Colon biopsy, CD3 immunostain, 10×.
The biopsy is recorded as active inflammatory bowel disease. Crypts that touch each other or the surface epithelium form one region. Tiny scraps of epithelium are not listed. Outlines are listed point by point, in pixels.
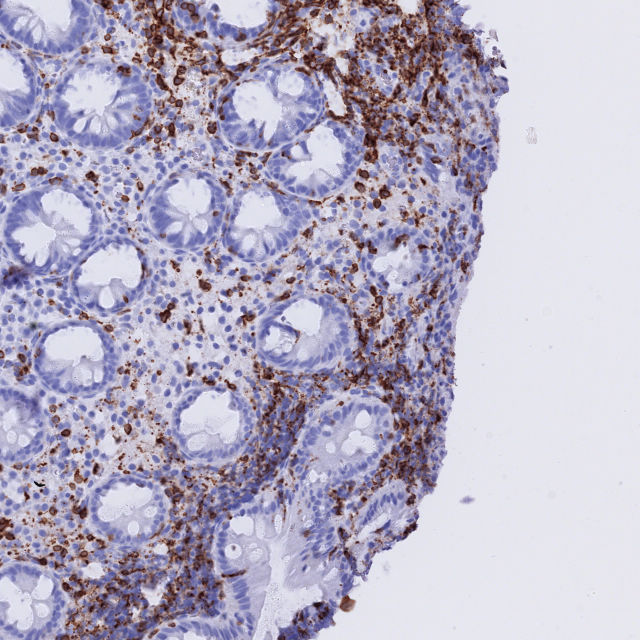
Epithelium:
13,51 10,56 14,65 20,68 24,86 11,90 0,87 0,130 12,129 25,121 39,102 38,74 22,55
0,0 0,27 32,53 52,57 71,54 94,32 92,10 83,0 68,0 69,23 55,24 50,30 28,5
83,57 64,74 54,89 52,110 56,126 81,149 116,150 150,127 154,98 142,72 134,65 109,58; excluding 117,86 110,97 110,102 104,107 101,114 95,108 91,108 88,112 85,107 71,110 70,104 64,99 68,91 77,91 77,87 72,83 76,75 80,80 83,80 92,74 97,76 105,74 105,81
310,70 289,58 257,61 230,85 216,109 222,134 238,149 265,152 272,181 252,182 230,201 206,170 174,173 149,208 159,241 195,251 220,235 245,264 267,262 298,241 314,220 311,203 340,192 365,158 364,134 329,110; excluding 244,196 248,193 253,193 262,200 272,197 273,203 279,212 277,221 273,224 267,224 262,228 241,227 236,223 237,217 241,209 245,207 243,201; excluding 169,188 181,179 186,184 191,179 204,180 205,187 210,191 211,196 206,211 192,216 180,205 174,206 170,202 172,195 168,192; excluding 329,129 331,137 341,146 340,154 342,161 336,164 338,173 334,175 323,168 318,168 307,178 300,180 289,171 290,168 295,164 311,161 313,159 313,153 308,147 308,140 311,134 318,126; excluding 240,87 263,83 273,101 281,106 281,118 268,138 265,136 266,122 253,117 244,120 237,111 238,105 234,99
175,0 177,15 188,33 204,41 230,40 236,44 259,40 269,32 278,14 276,0 266,0 265,17 261,23 239,26 226,21 220,8 214,3 208,4 204,0
24,194 3,229 4,243 24,272 34,278 67,274 79,305 101,316 119,315 145,296 152,275 148,256 127,236 101,240 103,217 71,179 59,175; excluding 135,251 135,258 140,267 135,286 127,286 120,278 112,278 105,284 79,282 85,272 83,265 95,253 108,251 110,248 118,252 122,247 125,250 132,248; excluding 39,222 56,231 56,237 50,242 46,254 47,257 41,265 38,265 35,259 31,259 25,254 22,254 21,250 25,245 14,238 14,234 17,231 26,227 33,227; excluding 42,197 57,189 63,192 62,194 64,197 67,197 70,194 74,195 83,207 90,211 90,215 87,219 87,232 82,234 63,216 54,210 48,213 43,207 41,201
385,224 360,246 359,259 383,290 409,291 432,271 430,245 416,228 403,223; excluding 409,252 403,257 403,260 396,267 390,265 384,271 379,272 373,266 374,261 377,258 385,257 388,253 396,253 402,246
47,328 32,358 33,370 47,389 60,396 90,397 116,381 122,352 106,329 83,319; excluding 100,341 101,356 98,359 95,355 83,354 77,362 73,359 52,358 46,346 50,336 61,330 73,331 77,327 90,329
330,294 302,292 276,304 258,328 260,357 285,371 311,371 337,361 351,346 352,326 345,309; excluding 283,312 293,305 296,307 302,306 305,301 316,304 322,308 320,328 316,334 309,336 304,331 294,328 283,315
0,386 0,463 14,465 43,452 48,423 38,398 20,388
92,491 88,500 90,522 111,544 141,548 162,536 169,506 154,482 133,474 116,474; excluding 99,513 99,510 103,507 101,499 105,497 110,490 116,490 119,484 123,484 127,487 135,484 139,488 147,488 152,492 150,497 140,500 138,504 135,502 121,508 114,508 107,505 106,509 103,510 101,514
378,402 354,400 324,410 304,433 282,486 269,498 223,516 215,554 231,614 213,622 172,623 149,639 257,636 272,583 272,544 280,548 285,586 292,592 316,587 321,595 299,609 288,625 278,625 275,632 268,629 262,639 317,639 322,630 333,627 335,615 352,606 351,593 362,570 338,535 332,507 392,443 395,419
240,391 235,388 217,386 211,395 215,399 227,392 227,408 238,413 238,426 231,440 221,433 215,432 209,425 194,429 182,420 183,412 208,391 206,387 192,389 178,403 173,412 171,430 178,446 189,460 202,461 207,464 228,462 251,447 251,440 255,433 255,415 251,403
408,486 396,485 375,498 358,516 356,533 359,535 366,528 377,535 393,530 396,524 415,507 416,495
3,568 0,582 7,578 22,593 29,594 32,612 24,623 18,620 10,623 7,613 10,605 0,597 0,631 11,639 51,639 61,627 67,608 67,597 59,578 50,570 34,564 16,562
Epithelium makes up about 35% of the tissue, in 15 regions, 6 cut by the border.